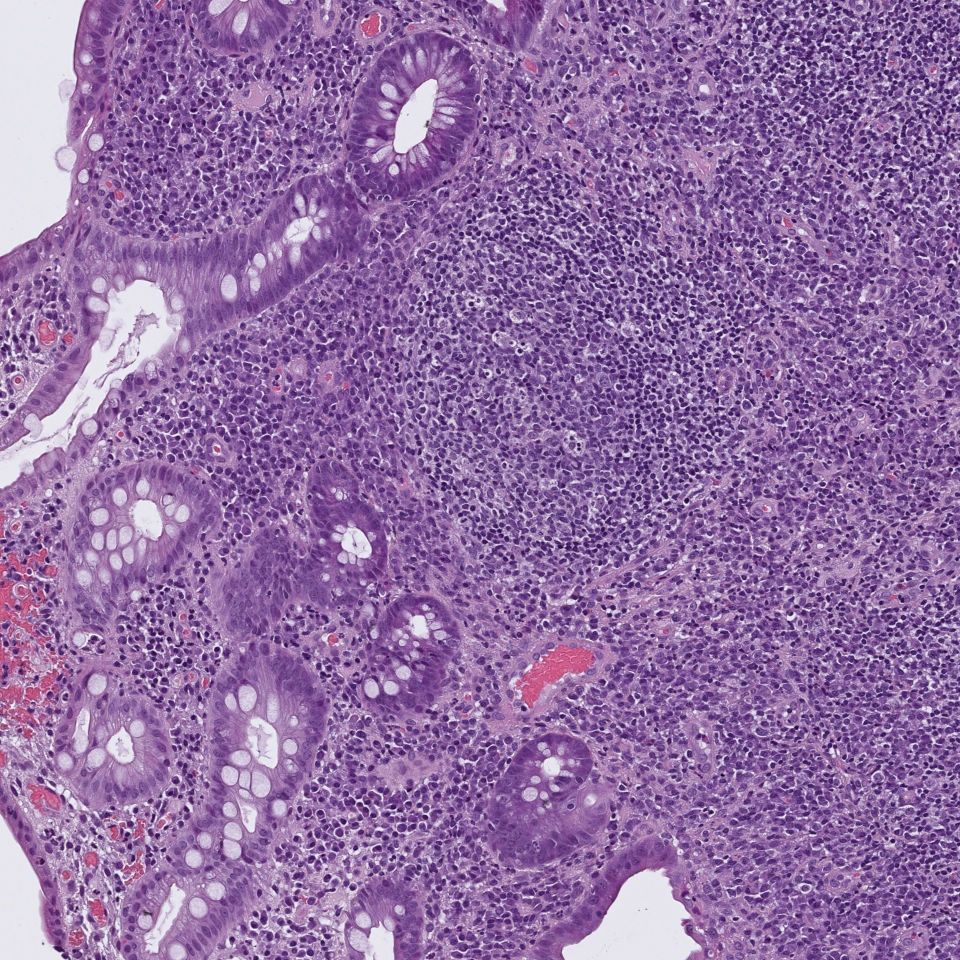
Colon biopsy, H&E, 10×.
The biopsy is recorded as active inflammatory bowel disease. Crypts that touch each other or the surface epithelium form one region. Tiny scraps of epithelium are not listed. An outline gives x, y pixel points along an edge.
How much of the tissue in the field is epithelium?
About 20%.
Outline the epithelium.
469,51 433,31 395,44 369,71 353,103 347,171 337,168 302,179 250,227 158,243 117,232 95,201 96,165 108,136 110,38 129,0 86,0 72,51 76,82 69,99 67,143 75,161 66,213 0,257 0,292 64,255 78,335 0,427 0,452 31,433 31,420 41,422 66,400 91,360 113,294 137,280 157,285 167,311 179,319 179,330 109,388 66,446 44,453 0,488 0,517 72,473 137,395 179,375 203,340 274,305 325,265 360,255 372,230 370,204 413,196 450,174 477,126 481,84; excluding 311,220 313,225 305,240 294,242 287,237 287,230 292,223 303,218 308,218; excluding 434,80 436,99 424,139 404,152 397,151 394,142 402,109 419,87 429,80
190,1 204,43 226,53 247,53 272,44 295,19 305,0
440,0 479,35 514,51 532,41 551,0 503,0 502,7 487,0
194,476 147,461 103,471 82,483 61,563 65,600 78,631 107,635 119,611 168,575 199,534 217,524 220,506; excluding 138,501 150,501 157,508 162,521 162,531 155,539 148,533 142,532 135,525 133,510
336,460 308,478 308,535 262,530 214,592 231,654 210,700 209,792 122,904 125,959 206,959 270,885 273,845 294,818 330,707 313,672 265,636 292,605 353,605 388,566 381,517; excluding 175,886 185,893 185,897 171,927 158,943 158,950 152,952 147,949 146,935 155,927 163,905 170,901 172,887; excluding 254,718 260,718 265,721 276,732 278,745 277,764 273,768 268,767 258,761 258,758 265,753 267,735 262,728 256,728 251,724 251,720; excluding 348,529 357,529 365,536 371,548 371,552 367,557 359,557 357,554 349,552 343,547 342,543 344,535
430,595 398,598 371,627 357,696 369,710 402,719 440,698 463,637 450,610
0,761 0,814 39,879 42,888 40,914 46,937 56,950 62,951 68,939 65,907 60,901 58,886 40,836 14,801
94,665 70,689 52,761 78,800 99,811 157,794 170,777 172,754 156,710; excluding 121,729 125,730 132,743 133,758 129,762 119,761 108,750 109,741
580,739 563,733 537,736 519,751 496,786 488,844 505,865 541,867 599,836 610,802 602,786 589,781 594,759
367,883 345,911 345,959 366,959 367,954 356,943 356,937 367,940 372,929 380,926 392,934 394,959 421,959 425,922 418,889 391,876 380,876
707,934 708,915 695,893 681,853 664,838 648,837 622,851 607,865 569,919 547,932 536,944 529,959 566,959 563,949 579,943 600,926 630,878 644,871 665,872 673,888 673,897 691,915 682,919 681,925 701,947 687,959 715,959